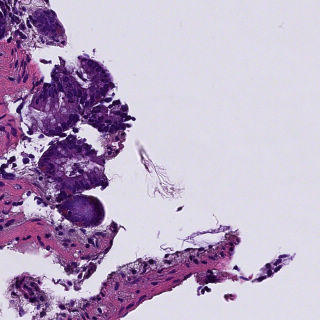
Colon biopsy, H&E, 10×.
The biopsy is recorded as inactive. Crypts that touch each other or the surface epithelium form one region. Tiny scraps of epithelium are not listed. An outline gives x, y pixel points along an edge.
Epithelium:
133,118 129,107 114,99 115,86 108,72 85,57 76,72 57,66 52,80 29,95 19,110 19,120 28,131 50,137 75,130 79,122 114,135 128,128
36,11 27,21 27,26 29,28 36,27 41,34 49,37 53,43 58,43 64,35 64,30 55,13 51,10
58,141 42,156 39,168 57,192 56,201 62,216 79,227 95,227 103,221 105,210 101,202 89,192 99,187 105,179 100,169 101,159 94,148 81,139
Epithelium makes up about 25% of the tissue, in 3 regions.